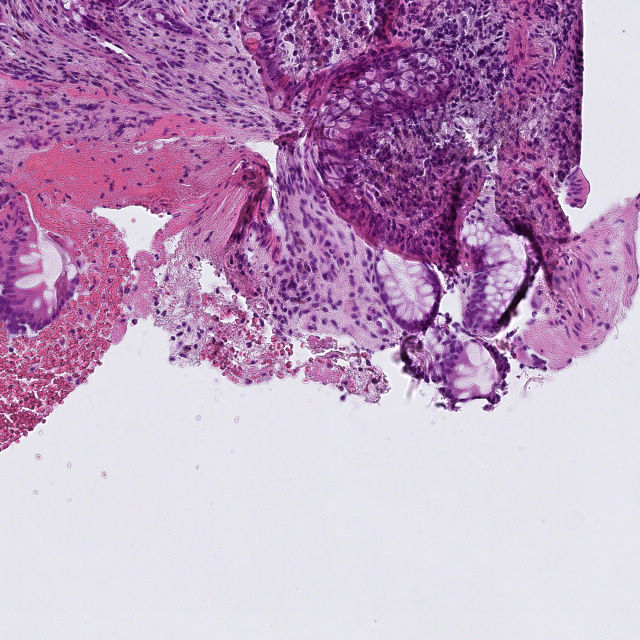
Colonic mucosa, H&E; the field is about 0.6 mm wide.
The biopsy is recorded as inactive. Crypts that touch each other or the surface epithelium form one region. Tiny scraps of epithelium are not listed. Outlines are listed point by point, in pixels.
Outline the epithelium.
(55, 0) (65, 13) (76, 16) (82, 22) (104, 8) (117, 7) (128, 0)
(248, 0) (241, 33) (261, 70) (256, 84) (279, 110) (303, 119) (334, 211) (376, 250) (375, 289) (391, 319) (413, 333) (400, 344) (404, 370) (439, 385) (456, 405) (495, 399) (511, 367) (485, 341) (462, 341) (435, 324) (443, 296) (437, 271) (468, 266) (472, 287) (463, 324) (493, 335) (509, 325) (540, 272) (542, 240) (528, 222) (488, 216) (477, 207) (488, 173) (480, 162) (450, 185) (442, 214) (419, 228) (380, 211) (357, 175) (357, 156) (395, 118) (449, 99) (457, 84) (452, 64) (440, 52) (399, 44) (300, 76) (286, 65) (276, 27) (278, 10) (290, 0)
(0, 192) (0, 326) (13, 333) (39, 331) (67, 312) (85, 284) (84, 265) (66, 237) (46, 231) (44, 238) (61, 258) (60, 273) (50, 285) (28, 196)
(577, 166) (566, 178) (566, 202) (569, 206) (580, 209) (587, 202) (590, 184) (582, 169)
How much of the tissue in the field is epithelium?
About 20%.